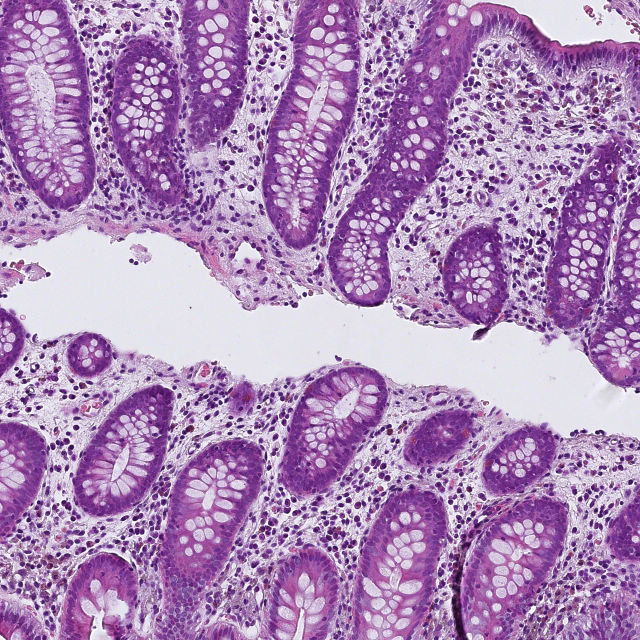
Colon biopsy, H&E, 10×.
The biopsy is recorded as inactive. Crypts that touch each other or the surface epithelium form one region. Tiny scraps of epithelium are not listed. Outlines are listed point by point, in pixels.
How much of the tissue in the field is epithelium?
About 50%.
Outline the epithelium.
(3, 0) (1, 128) (28, 186) (63, 211) (86, 200) (97, 173) (88, 66) (64, 0); excluding (31, 65) (42, 66) (52, 82) (55, 94) (49, 110) (42, 107) (40, 100) (33, 99) (37, 90) (30, 84) (27, 70)
(141, 38) (123, 53) (115, 69) (109, 123) (126, 170) (147, 198) (163, 208) (175, 205) (184, 192) (173, 158) (182, 94) (170, 52) (150, 38)
(252, 0) (184, 0) (181, 33) (190, 96) (188, 137) (198, 149) (216, 142) (241, 106) (248, 79)
(360, 0) (304, 0) (296, 16) (293, 68) (268, 130) (262, 194) (272, 225) (297, 250) (318, 233) (356, 110)
(639, 43) (608, 39) (563, 45) (531, 18) (500, 3) (407, 0) (418, 15) (420, 30) (392, 103) (378, 160) (340, 220) (328, 252) (330, 273) (343, 296) (366, 308) (387, 298) (392, 286) (390, 240) (435, 179) (447, 149) (451, 100) (481, 43) (517, 42) (552, 79) (571, 79) (588, 70) (612, 71) (639, 104)
(478, 225) (456, 239) (446, 254) (443, 285) (462, 317) (489, 325) (508, 298) (509, 276) (499, 234) (492, 227)
(618, 139) (598, 148) (591, 165) (564, 200) (547, 273) (546, 303) (549, 316) (561, 328) (582, 323) (603, 290) (623, 162) (623, 145)
(639, 189) (626, 208) (614, 252) (616, 305) (586, 346) (601, 375) (625, 389) (639, 384)
(1, 308) (0, 379) (19, 360) (26, 342) (23, 325) (14, 315)
(86, 332) (69, 345) (67, 362) (77, 376) (90, 379) (99, 376) (111, 365) (113, 351) (105, 338) (93, 332)
(247, 380) (236, 382) (229, 393) (229, 409) (234, 414) (246, 413) (254, 405) (255, 387)
(378, 371) (363, 365) (334, 369) (304, 392) (293, 414) (282, 462) (283, 479) (291, 491) (310, 496) (327, 489) (381, 422) (388, 390)
(17, 422) (0, 423) (0, 543) (36, 498) (48, 461) (42, 436)
(339, 574) (320, 550) (299, 550) (280, 563) (256, 636) (226, 624) (202, 625) (205, 588) (223, 568) (264, 473) (257, 446) (225, 440) (193, 458) (174, 485) (159, 553) (163, 610) (152, 630) (143, 634) (136, 627) (140, 601) (134, 570) (118, 555) (104, 553) (84, 563) (73, 579) (58, 639) (90, 639) (101, 611) (109, 639) (294, 639) (300, 618) (301, 639) (328, 639)
(169, 389) (153, 385) (129, 396) (82, 453) (73, 490) (88, 514) (103, 518) (123, 513) (138, 503) (155, 481) (167, 451) (175, 399)
(432, 492) (401, 493) (379, 514) (361, 552) (348, 639) (418, 639) (449, 526)
(470, 415) (464, 410) (445, 410) (427, 418) (404, 447) (406, 462) (427, 467) (453, 456) (465, 446) (473, 431)
(562, 503) (529, 499) (489, 527) (453, 606) (456, 639) (518, 639) (566, 541) (569, 515)
(553, 435) (540, 426) (527, 426) (507, 435) (484, 460) (482, 480) (487, 490) (498, 496) (509, 495) (539, 480) (556, 455)
(639, 488) (612, 523) (608, 536) (609, 547) (615, 556) (631, 563) (639, 563)
(0, 598) (0, 636) (5, 639) (50, 639) (39, 620) (23, 606)
(638, 619) (630, 604) (610, 599) (576, 619) (559, 639) (639, 639)